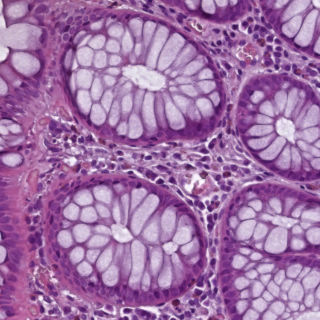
Colon biopsy, H&E, 10×.
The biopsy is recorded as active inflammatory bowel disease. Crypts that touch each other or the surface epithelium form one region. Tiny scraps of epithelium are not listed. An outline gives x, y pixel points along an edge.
Epithelium makes up about 70% of the tissue, in 6 regions, 5 cut by the border.
Epithelium:
166,20 82,0 1,0 5,25 25,36 0,61 0,319 36,319 25,294 22,199 50,105 67,106 97,136 134,148 199,141 219,126 228,100 223,74 201,43; excluding 125,69 131,67 144,67 149,71 162,76 164,78 164,85 155,90 143,87 126,76
158,0 193,17 222,25 242,17 250,9 252,0
253,77 235,113 236,131 248,153 283,178 319,180 319,96 285,73
257,0 272,28 291,49 319,60 319,0
51,188 46,252 74,295 146,307 181,297 204,270 204,229 170,191 120,174 69,176
242,189 221,212 218,278 227,315 297,319 319,313 319,197 277,183